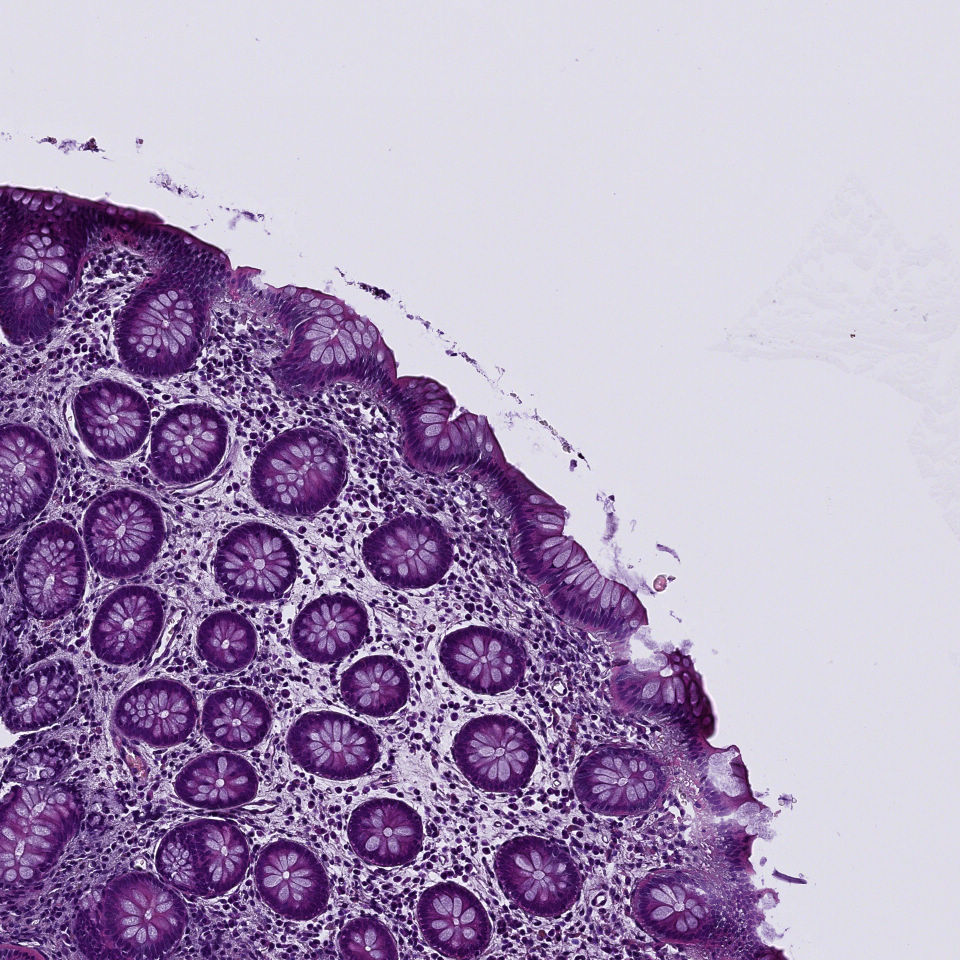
Colonic mucosa, H&E; the field is about 0.9 mm wide.
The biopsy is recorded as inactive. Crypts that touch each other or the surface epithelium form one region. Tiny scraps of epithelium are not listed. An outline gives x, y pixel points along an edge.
Epithelium:
(0, 186) (0, 326) (11, 342) (34, 342) (56, 327) (89, 248) (123, 245) (154, 270) (116, 323) (115, 344) (129, 373) (158, 381) (186, 371) (202, 349) (214, 303) (237, 300) (289, 339) (274, 374) (283, 391) (297, 396) (353, 383) (396, 417) (414, 465) (455, 471) (480, 485) (510, 521) (509, 544) (522, 572) (561, 618) (610, 645) (614, 700) (657, 722) (668, 737) (661, 756) (617, 743) (592, 753) (574, 776) (579, 798) (607, 816) (637, 815) (659, 803) (674, 770) (681, 769) (694, 783) (697, 806) (718, 820) (707, 841) (708, 868) (656, 869) (636, 888) (631, 916) (657, 941) (695, 945) (708, 959) (785, 959) (759, 935) (763, 892) (753, 882) (750, 858) (764, 805) (752, 793) (740, 748) (710, 742) (715, 718) (687, 656) (662, 652) (659, 665) (649, 669) (631, 659) (631, 639) (648, 622) (646, 609) (565, 533) (564, 508) (507, 461) (484, 417) (456, 415) (455, 400) (431, 378) (399, 375) (374, 324) (334, 295) (260, 283) (259, 270) (234, 267) (217, 247) (149, 212)
(100, 380) (87, 386) (74, 401) (75, 423) (92, 452) (118, 461) (136, 452) (144, 443) (151, 414) (142, 395) (112, 380)
(21, 424) (0, 427) (0, 537) (16, 531) (45, 507) (58, 475) (48, 441)
(160, 508) (147, 496) (130, 489) (109, 492) (86, 513) (86, 549) (74, 529) (64, 523) (50, 522) (36, 528) (20, 550) (16, 569) (24, 608) (38, 620) (48, 622) (69, 614) (82, 600) (86, 588) (87, 554) (94, 568) (111, 579) (145, 570) (155, 560) (166, 536)
(206, 404) (180, 405) (156, 425) (149, 462) (162, 481) (171, 485) (196, 483) (210, 475) (220, 463) (227, 447) (229, 427) (223, 417)
(325, 431) (289, 430) (259, 455) (251, 472) (251, 489) (264, 508) (286, 517) (309, 517) (337, 497) (348, 460) (342, 444)
(146, 586) (124, 587) (102, 604) (90, 631) (91, 647) (101, 660) (122, 666) (150, 653) (164, 626) (163, 603)
(221, 611) (200, 627) (197, 647) (207, 662) (229, 673) (249, 664) (256, 651) (257, 635) (244, 616) (234, 611)
(249, 522) (235, 529) (219, 545) (214, 559) (215, 578) (236, 598) (268, 603) (279, 599) (294, 582) (299, 557) (281, 530) (261, 522)
(345, 594) (325, 594) (312, 601) (294, 622) (291, 633) (293, 644) (312, 662) (329, 664) (342, 660) (362, 643) (368, 633) (366, 609)
(406, 514) (376, 530) (366, 540) (362, 556) (367, 568) (384, 584) (397, 589) (423, 589) (445, 575) (454, 550) (449, 535) (435, 520)
(445, 639) (440, 649) (445, 670) (456, 683) (477, 694) (491, 696) (507, 691) (525, 672) (525, 649) (508, 632) (488, 626) (470, 626)
(60, 740) (30, 749) (0, 772) (0, 892) (16, 900) (37, 888) (86, 813) (85, 794) (66, 781) (73, 754)
(69, 661) (40, 665) (16, 683) (0, 672) (0, 718) (8, 729) (27, 733) (52, 725) (65, 715) (79, 690) (76, 671)
(146, 680) (119, 700) (112, 715) (113, 723) (128, 737) (156, 748) (183, 742) (194, 729) (197, 719) (195, 698) (178, 681) (165, 678)
(175, 783) (175, 791) (184, 802) (206, 810) (244, 805) (254, 798) (259, 785) (251, 764) (230, 752) (202, 755) (184, 769)
(218, 691) (204, 706) (202, 723) (207, 736) (214, 743) (234, 750) (247, 750) (260, 744) (273, 720) (264, 699) (246, 689)
(291, 728) (287, 748) (293, 759) (308, 772) (330, 780) (361, 777) (379, 758) (380, 746) (372, 729) (348, 715) (312, 712)
(363, 658) (343, 675) (341, 691) (347, 704) (359, 713) (382, 718) (407, 702) (410, 680) (399, 662) (387, 655)
(471, 720) (456, 736) (453, 745) (455, 761) (462, 773) (477, 787) (493, 793) (525, 786) (539, 757) (536, 739) (527, 727) (504, 714)
(242, 831) (222, 819) (172, 830) (156, 852) (157, 875) (130, 873) (80, 902) (73, 927) (80, 951) (89, 959) (161, 957) (188, 922) (181, 893) (212, 898) (244, 879) (251, 856)
(280, 839) (262, 852) (255, 868) (255, 883) (272, 909) (305, 921) (325, 909) (330, 895) (328, 876) (307, 847)
(367, 801) (354, 812) (348, 826) (348, 837) (356, 853) (364, 860) (385, 867) (401, 866) (413, 860) (424, 838) (423, 824) (417, 812) (392, 798)
(430, 887) (417, 907) (425, 939) (448, 957) (478, 957) (492, 936) (488, 914) (480, 901) (469, 890) (453, 882)
(507, 843) (497, 854) (495, 870) (509, 897) (529, 914) (544, 918) (568, 910) (579, 898) (582, 882) (567, 852) (535, 836)
(0, 945) (0, 959) (41, 959) (36, 953) (20, 945)
(339, 937) (345, 959) (398, 959) (394, 939) (386, 927) (376, 920) (356, 919)
Epithelium makes up about 50% of the tissue, in 27 regions, 8 cut by the border.